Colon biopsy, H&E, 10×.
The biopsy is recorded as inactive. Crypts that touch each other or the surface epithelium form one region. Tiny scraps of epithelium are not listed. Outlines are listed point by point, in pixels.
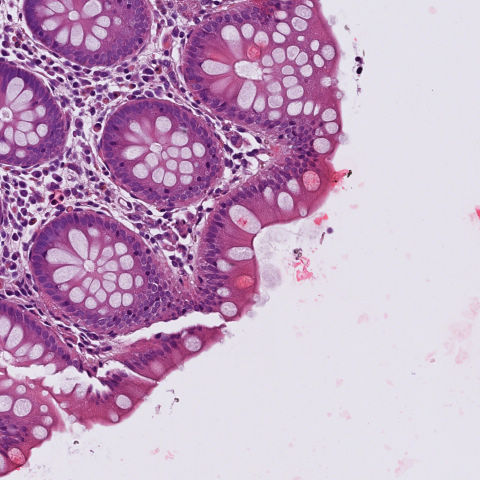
Epithelium:
0,60 0,163 27,168 59,155 69,128 55,99 37,76
23,5 35,38 89,68 131,57 146,45 152,30 146,0 25,0
319,0 245,0 189,38 181,65 189,89 218,116 270,140 268,163 211,212 193,278 180,281 110,216 73,211 33,241 30,268 49,302 112,337 194,312 231,322 249,309 260,285 255,238 308,217 335,181 341,51
116,110 103,132 102,157 114,182 130,195 180,208 199,201 222,176 227,161 215,135 185,108 142,99
221,328 197,324 125,345 115,357 122,367 100,380 101,390 75,384 56,392 42,378 17,379 0,364 0,477 24,466 63,427 64,414 85,426 111,426 112,415 131,415 158,382 216,343
0,300 0,358 9,355 19,368 52,367 54,375 68,368 81,374 89,372 82,357 54,331 19,306
Epithelium makes up about 65% of the tissue, in 6 regions, 5 cut by the border.